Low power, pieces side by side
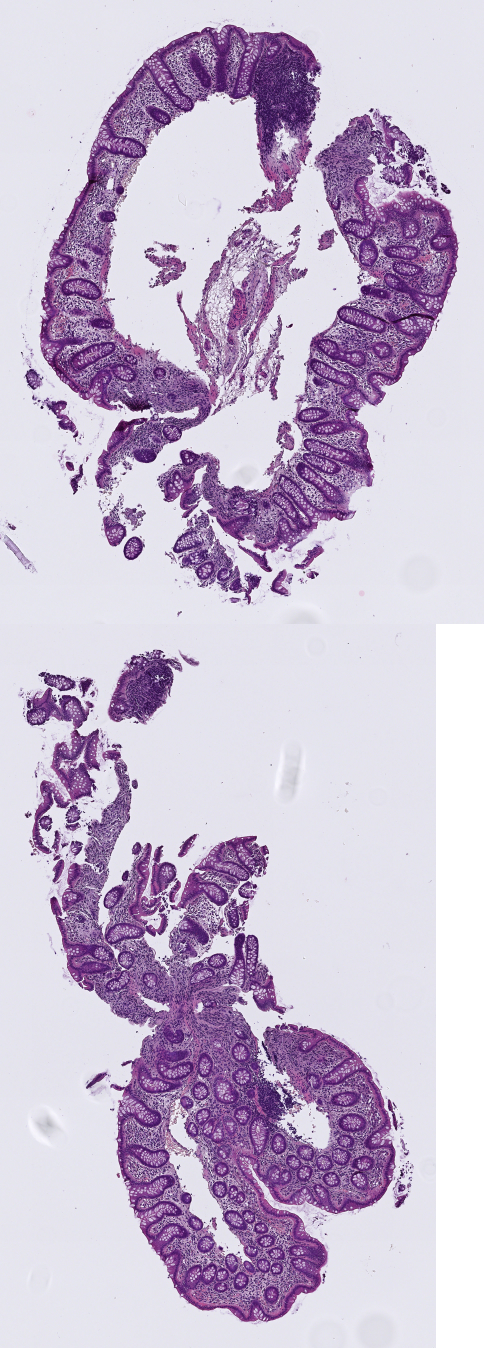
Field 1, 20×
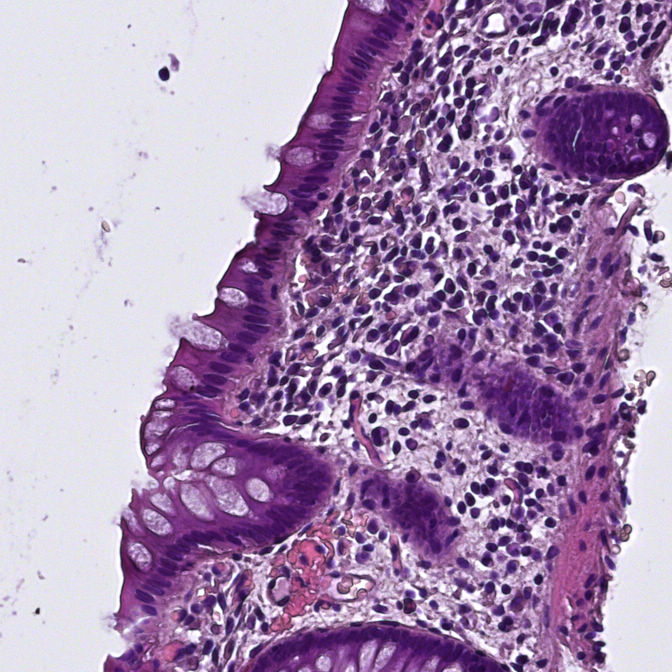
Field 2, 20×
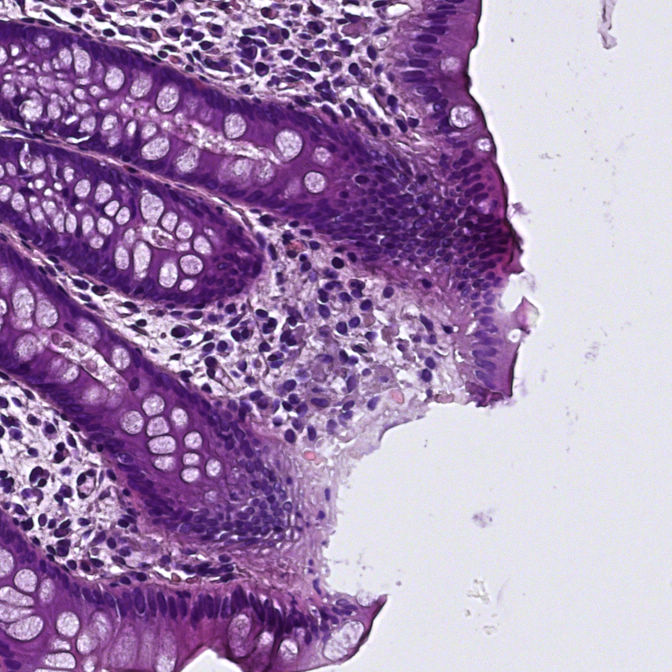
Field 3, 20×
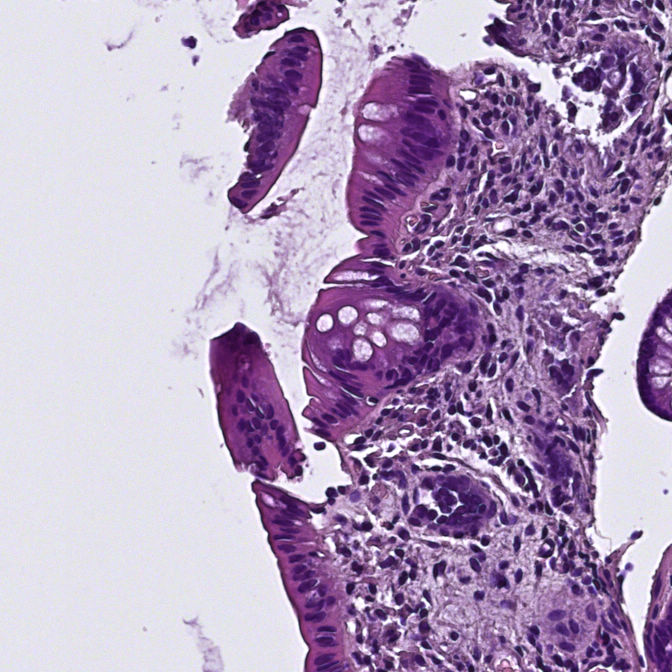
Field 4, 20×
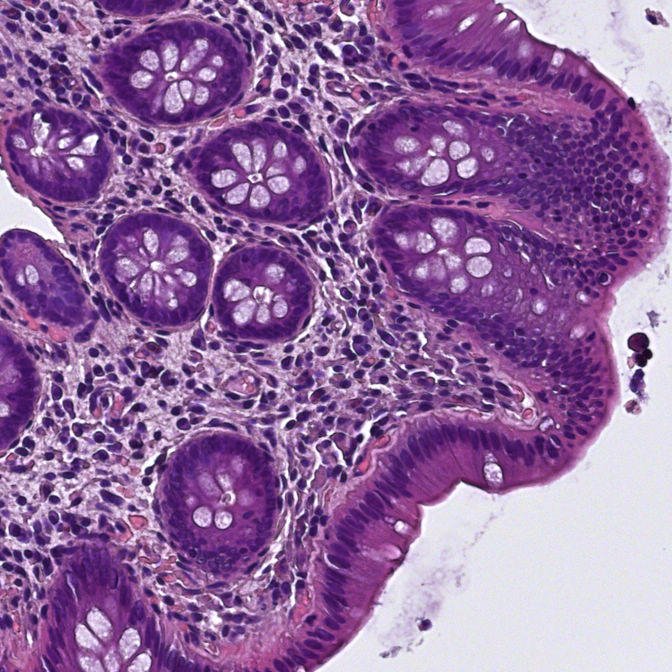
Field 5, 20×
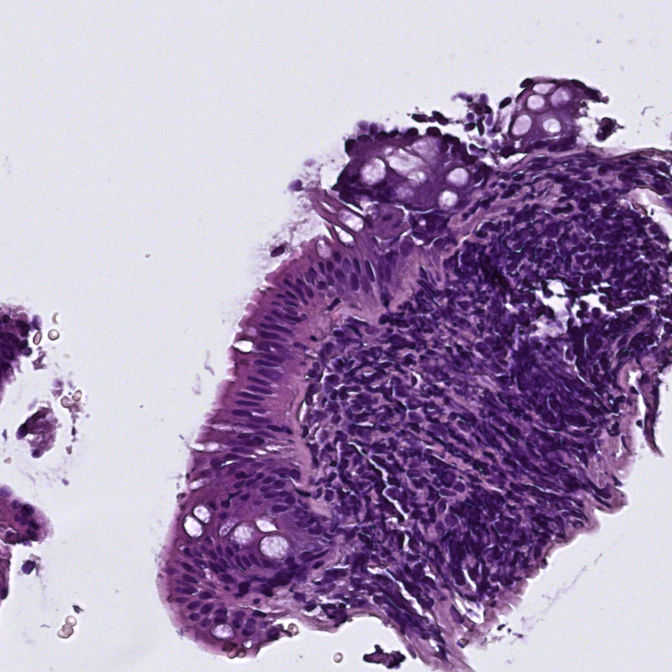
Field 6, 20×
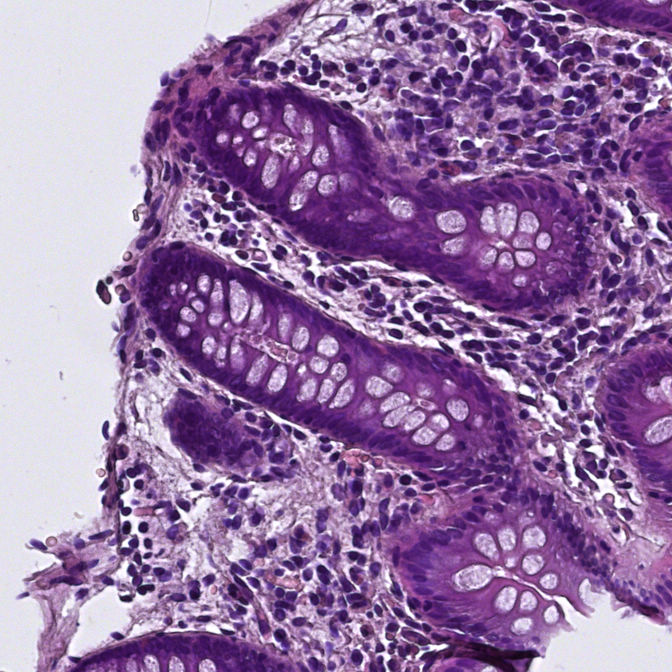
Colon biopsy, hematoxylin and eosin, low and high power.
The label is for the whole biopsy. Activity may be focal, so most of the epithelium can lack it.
Inactive: the epithelium is free of neutrophils.